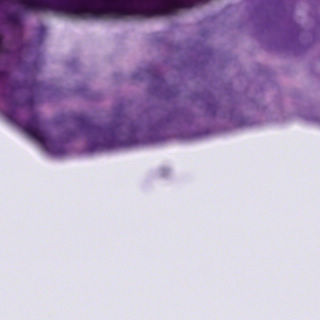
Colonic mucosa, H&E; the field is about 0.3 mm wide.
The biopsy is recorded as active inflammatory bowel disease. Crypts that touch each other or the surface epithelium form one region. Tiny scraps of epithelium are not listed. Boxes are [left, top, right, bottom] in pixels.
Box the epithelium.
[237, 0, 319, 79]
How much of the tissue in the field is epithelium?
About 10%.